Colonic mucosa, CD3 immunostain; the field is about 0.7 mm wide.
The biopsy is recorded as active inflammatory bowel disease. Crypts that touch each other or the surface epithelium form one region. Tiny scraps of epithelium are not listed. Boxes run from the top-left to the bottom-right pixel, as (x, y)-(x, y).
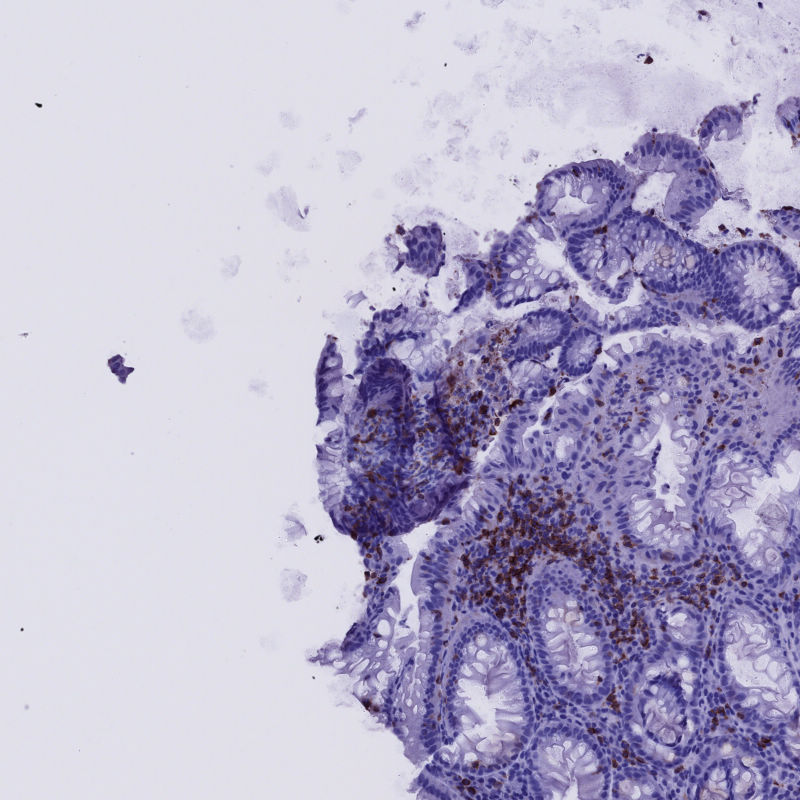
Epithelium:
(313, 105)-(799, 799)
(774, 97)-(799, 137)
(396, 223)-(447, 275)
(765, 203)-(799, 241)
(527, 563)-(614, 705)
(621, 605)-(708, 769)
(716, 596)-(799, 769)
(692, 735)-(772, 799)
Epithelium makes up about 65% of the tissue, in 8 regions, 5 cut by the border.